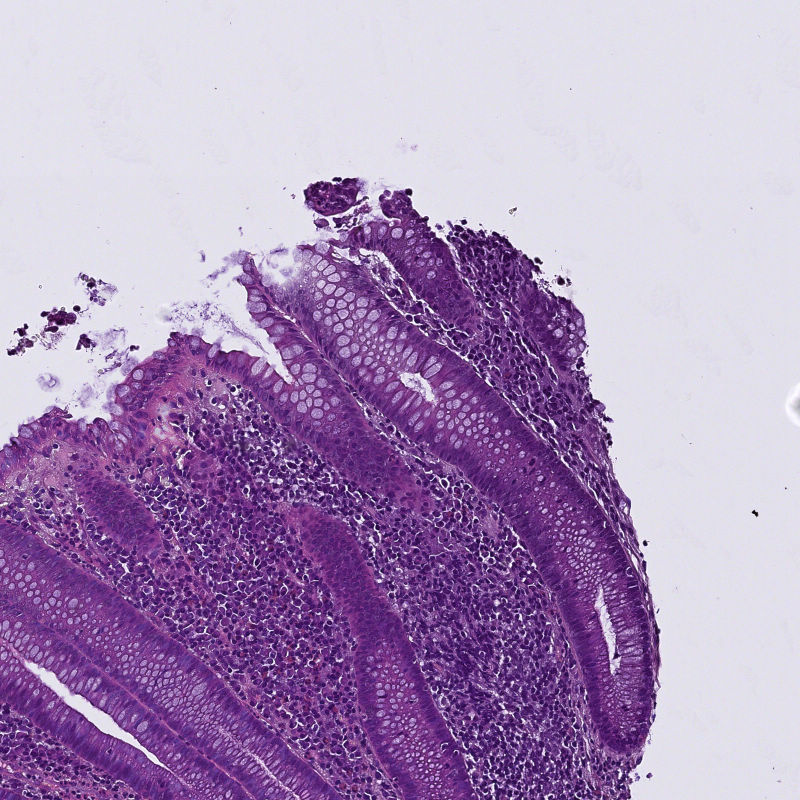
Colonic mucosa, H&E; the field is about 0.7 mm wide.
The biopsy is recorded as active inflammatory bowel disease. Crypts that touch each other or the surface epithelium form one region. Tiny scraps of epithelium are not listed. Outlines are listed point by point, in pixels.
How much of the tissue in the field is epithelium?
About 45%.
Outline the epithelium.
(0, 451) (2, 485) (44, 445) (63, 445) (68, 452) (64, 473) (88, 514) (123, 544) (143, 554) (156, 552) (160, 538) (151, 515) (105, 472) (105, 462) (127, 464) (144, 454) (166, 395) (189, 369) (205, 368) (248, 388) (285, 427) (351, 477) (392, 496) (406, 492) (414, 483) (409, 468) (366, 422) (331, 362) (370, 405) (459, 468) (508, 517) (558, 599) (600, 741) (624, 755) (639, 749) (649, 734) (656, 683) (652, 629) (642, 578) (619, 536) (555, 452) (470, 365) (425, 336) (387, 301) (362, 259) (363, 252) (382, 253) (442, 317) (459, 327) (474, 322) (473, 300) (453, 256) (413, 207) (409, 189) (396, 191) (390, 200) (381, 195) (383, 216) (341, 238) (299, 245) (307, 266) (296, 278) (272, 281) (251, 257) (243, 260) (239, 279) (247, 308) (279, 353) (285, 375) (258, 355) (226, 351) (198, 334) (175, 332) (165, 348) (125, 370) (124, 380) (112, 390) (107, 419) (88, 422) (46, 413) (21, 426)
(358, 180) (356, 178) (342, 180) (335, 177) (333, 180) (337, 183) (334, 185) (322, 181) (311, 184) (303, 191) (305, 202) (320, 214) (330, 215) (342, 212) (361, 201) (356, 200) (356, 195) (361, 188) (357, 185)
(532, 290) (520, 304) (523, 320) (562, 376) (572, 376) (586, 348) (584, 317) (569, 300)
(305, 512) (299, 521) (300, 538) (350, 618) (357, 640) (358, 702) (367, 735) (403, 799) (478, 799) (402, 622) (375, 582) (357, 542) (337, 520) (316, 510)
(0, 519) (0, 701) (147, 799) (343, 799) (189, 650); excluding (28, 665) (31, 663) (40, 669) (52, 673) (56, 679) (72, 694) (84, 698) (92, 706) (105, 713) (119, 728) (128, 733) (139, 744) (139, 746) (135, 747) (120, 738) (114, 737) (102, 731) (85, 715) (70, 706)